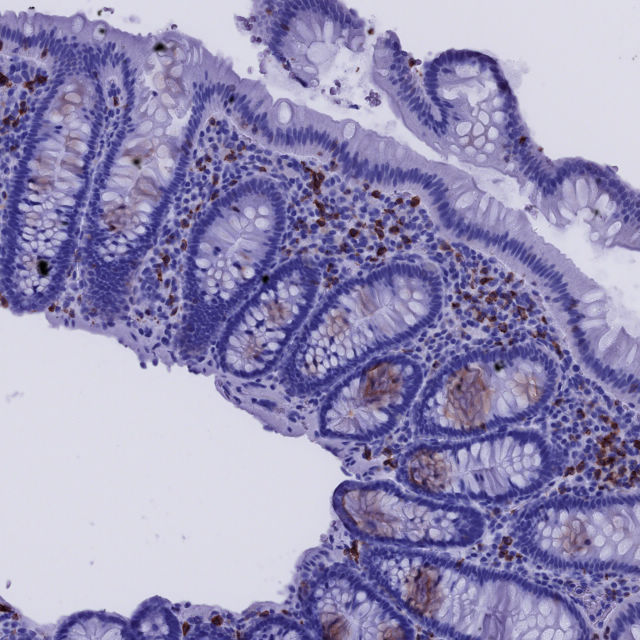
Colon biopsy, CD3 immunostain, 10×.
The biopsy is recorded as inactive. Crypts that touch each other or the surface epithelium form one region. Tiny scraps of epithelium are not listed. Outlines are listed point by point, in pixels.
Epithelium:
0,11 0,52 35,57 51,73 9,185 0,289 13,312 40,312 57,300 86,205 85,307 97,322 114,320 187,176 198,132 222,113 266,145 315,156 352,182 415,193 451,237 535,285 585,367 639,409 639,335 614,323 606,289 532,223 580,223 593,245 639,252 639,190 590,161 551,160 492,58 448,50 426,67 424,91 396,35 373,45 371,81 436,160 352,119 276,98 188,36 133,35 81,14; excluding 460,167 464,165 471,169 493,171 513,180 519,188 519,194 528,200 528,204 523,208 507,205 486,190 476,177; excluding 114,77 121,83 125,93 123,113 119,128 109,146 96,178 93,180 90,170 107,115 107,100 105,97 104,85 109,78
254,0 256,30 301,90 315,91 341,50 359,55 369,49 365,22 338,0
263,177 219,197 194,225 185,257 184,313 175,338 183,357 204,352 225,317 237,309 217,353 222,369 242,379 264,376 276,366 319,286 318,271 300,257 278,268 247,298 275,260 286,227 284,196 275,182
429,265 391,263 340,283 284,364 281,382 287,392 310,395 372,354 409,345 441,313 443,282
419,365 407,356 389,355 349,376 319,407 322,435 342,444 367,443 388,435 422,384
332,497 349,532 374,544 363,557 369,574 441,637 639,639 639,595 617,611 601,639 551,589 421,550 465,548 481,538 482,514 456,499 505,504 537,492 563,468 562,454 532,430 482,435 529,419 547,405 558,371 542,349 475,349 455,357 428,383 412,410 417,428 427,436 470,439 421,443 405,452 399,472 423,498 389,481 346,481
639,493 541,500 511,514 511,536 531,559 556,572 639,578
180,623 163,600 154,598 131,618 82,611 60,626 55,639 178,639
183,639 237,639 235,639 230,632 214,622 208,622 196,627
241,639 315,639 302,624 278,614 265,615 255,621
305,582 305,619 320,639 414,639 409,621 344,565 321,567
Epithelium makes up about 65% of the tissue, in 11 regions, 8 cut by the border.